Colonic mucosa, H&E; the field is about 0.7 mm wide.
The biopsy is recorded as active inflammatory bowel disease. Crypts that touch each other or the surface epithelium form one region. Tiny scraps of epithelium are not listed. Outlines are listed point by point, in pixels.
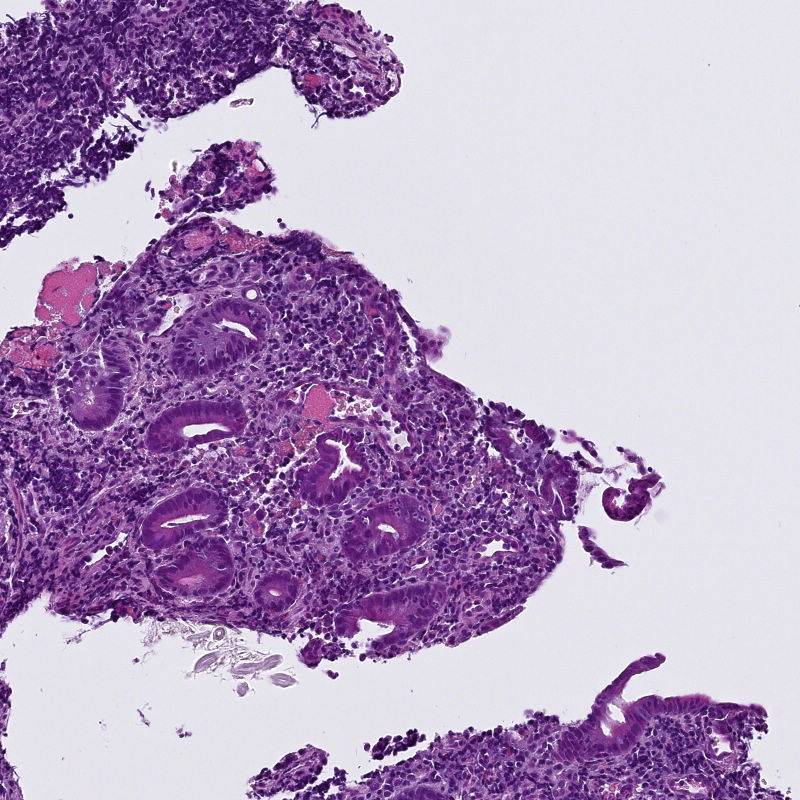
Epithelium:
111,339 101,344 102,362 76,369 60,390 63,408 73,423 84,430 98,431 110,426 119,415 132,383 127,355
263,307 251,300 224,298 200,311 176,338 170,354 174,372 189,381 202,379 249,358 266,337 268,316
191,488 152,511 143,521 142,540 154,550 191,540 172,563 158,571 157,582 174,595 199,599 223,591 233,578 235,564 223,541 207,535 208,528 224,521 227,502 211,490
248,418 234,400 189,401 163,413 150,426 146,443 152,452 168,455 236,436
341,426 318,438 313,463 297,474 300,493 312,504 339,503 367,477 368,462 359,437
427,512 409,496 393,498 346,526 341,539 343,551 349,559 365,563 404,550 427,531
484,417 483,421 486,436 493,447 511,461 517,461 522,450 512,434 513,430 525,430 527,435 541,449 552,445 551,440 542,426 538,426 532,420 527,420 520,410 508,406 503,402 495,404
562,459 545,472 540,486 540,493 550,507 550,515 559,520 567,521 573,517 578,499 578,476 572,463 567,459
659,477 651,474 642,479 632,479 627,489 608,489 602,497 606,513 612,519 622,522 638,516 650,503 649,489 658,483
285,571 272,572 258,583 254,599 265,611 278,613 289,608 300,593 301,586 298,580
318,638 311,639 301,650 302,661 309,668 316,667 322,659 320,656 320,646 322,641
450,592 439,583 426,583 373,595 345,606 335,619 335,628 340,636 349,638 361,630 361,620 376,623 385,629 390,626 391,630 382,635 377,643 386,648 395,648 429,623 442,609
581,526 579,528 579,537 583,543 584,549 593,559 607,569 618,566 620,564 619,561 613,559 591,540 590,530 585,526
736,706 719,703 700,694 649,695 636,701 625,701 622,694 631,678 655,669 663,662 660,656 646,656 632,663 598,696 590,715 581,724 562,735 557,742 555,757 570,763 617,756 628,751 658,717 696,716 719,721 732,714
394,799 446,799 446,798 437,790 431,787 419,786 406,790
Epithelium makes up about 15% of the tissue, in 15 regions, 1 cut by the border.